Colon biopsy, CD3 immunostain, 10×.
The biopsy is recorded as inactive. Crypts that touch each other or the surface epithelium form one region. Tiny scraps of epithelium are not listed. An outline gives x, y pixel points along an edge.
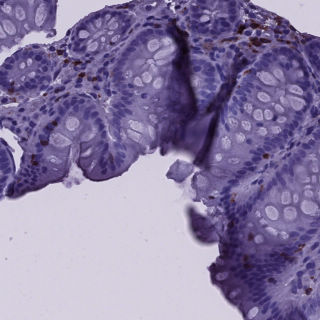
Epithelium:
44,51 29,47 18,50 0,66 0,88 17,98 38,92 51,80 53,72 52,60
0,54 27,35 53,27 57,15 55,0 0,0
139,30 111,70 110,118 87,97 62,101 20,162 16,195 62,182 73,165 105,181 153,152 185,155 197,169 191,188 205,208 189,208 189,227 201,243 218,246 210,276 243,319 319,319 319,285 308,296 287,287 319,235 319,126 265,182 240,190 304,121 313,102 308,65 319,75 319,38 303,54 287,46 266,52 226,97 215,67 193,56 175,27
134,17 112,7 89,14 71,31 72,50 87,58 96,58 110,51 129,34 135,23
187,17 187,23 195,34 218,38 230,33 240,21 240,6 237,0 193,0
0,140 0,196 12,173 10,154
Epithelium makes up about 70% of the tissue, in 6 regions, 5 cut by the border.